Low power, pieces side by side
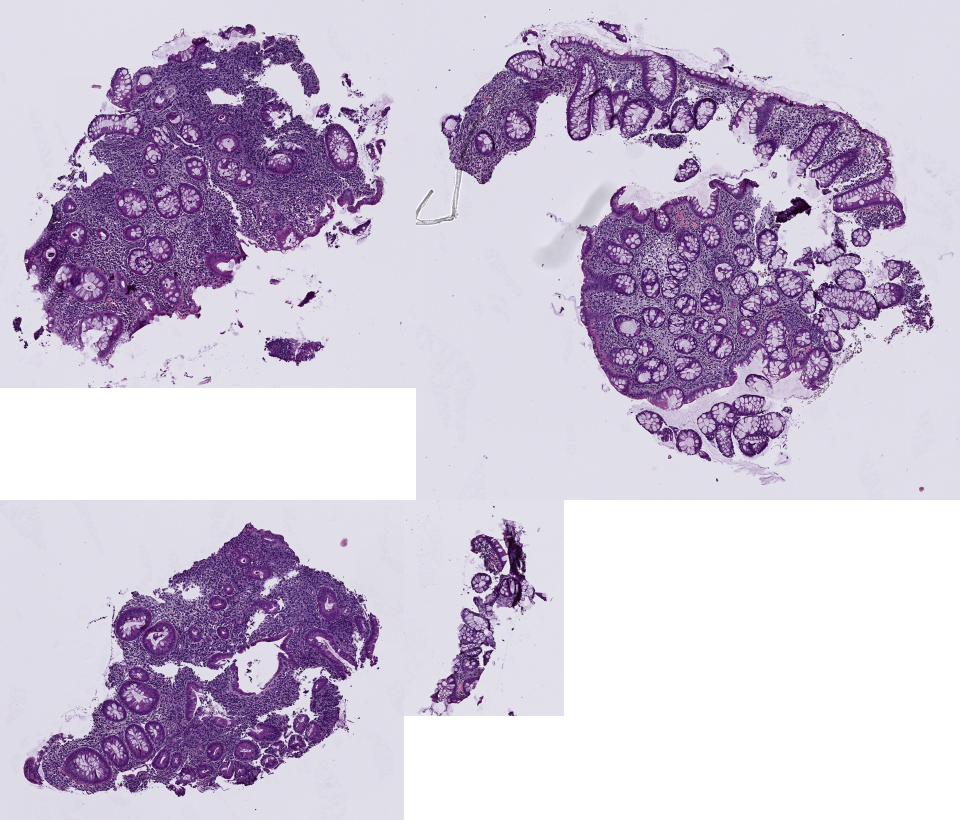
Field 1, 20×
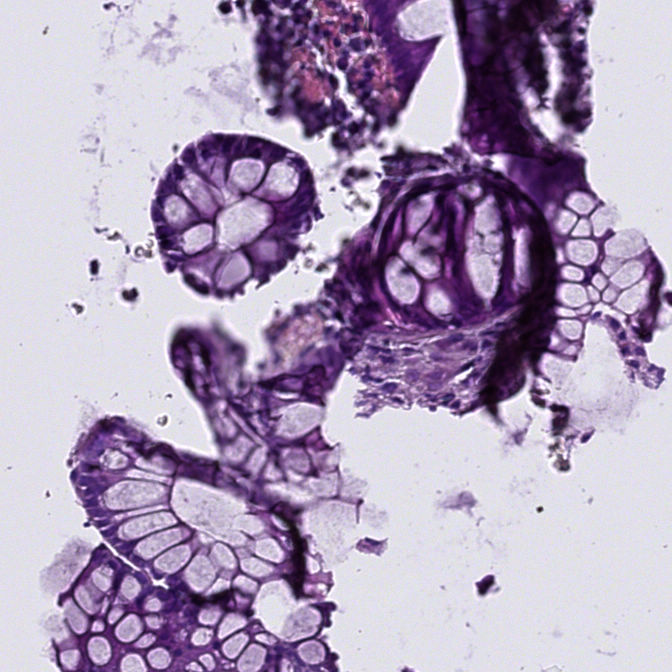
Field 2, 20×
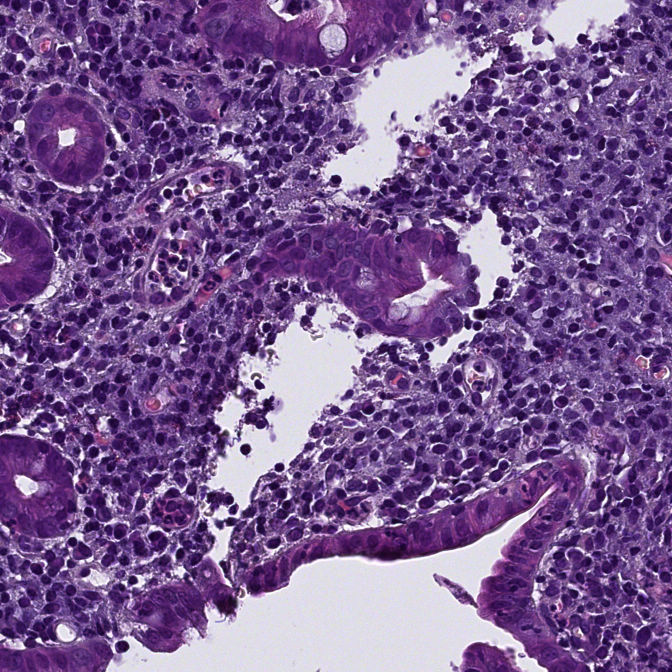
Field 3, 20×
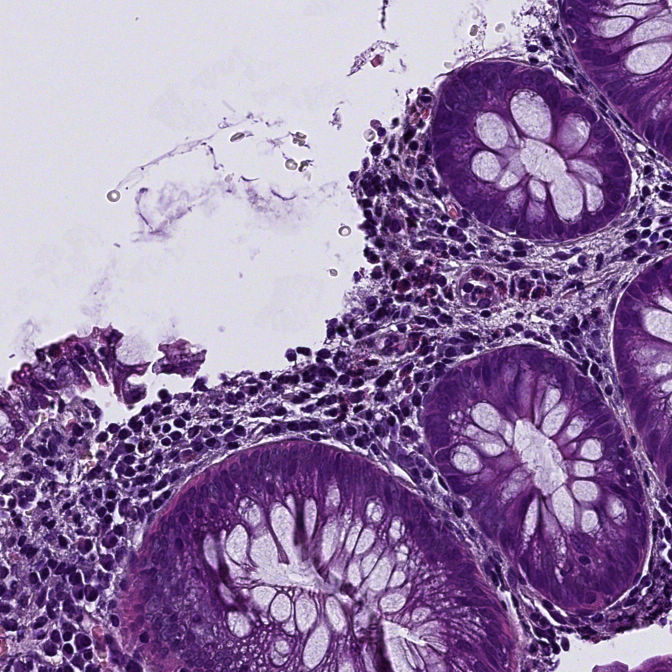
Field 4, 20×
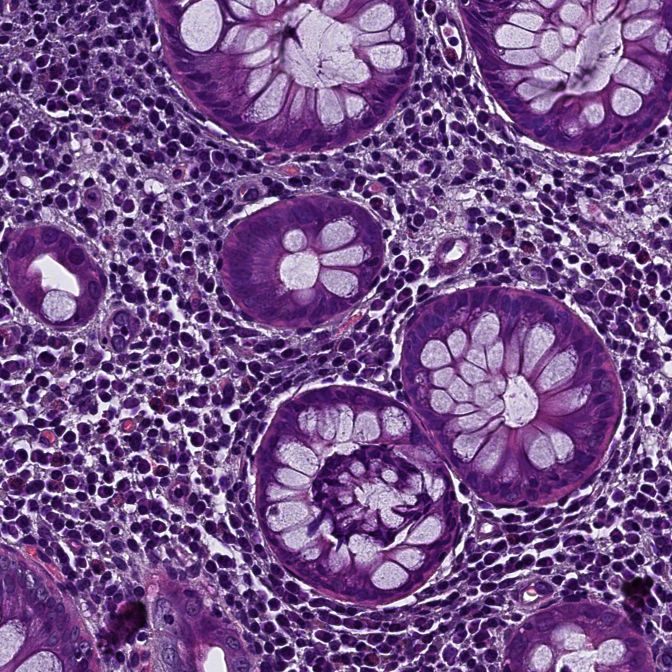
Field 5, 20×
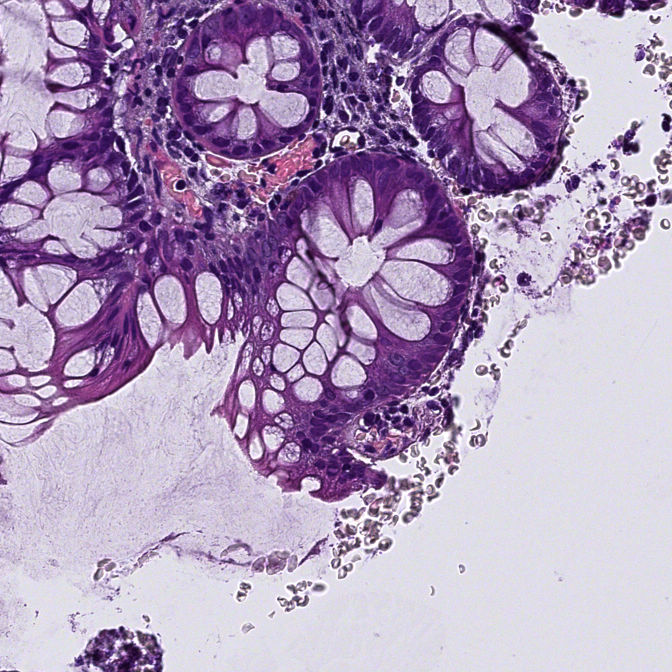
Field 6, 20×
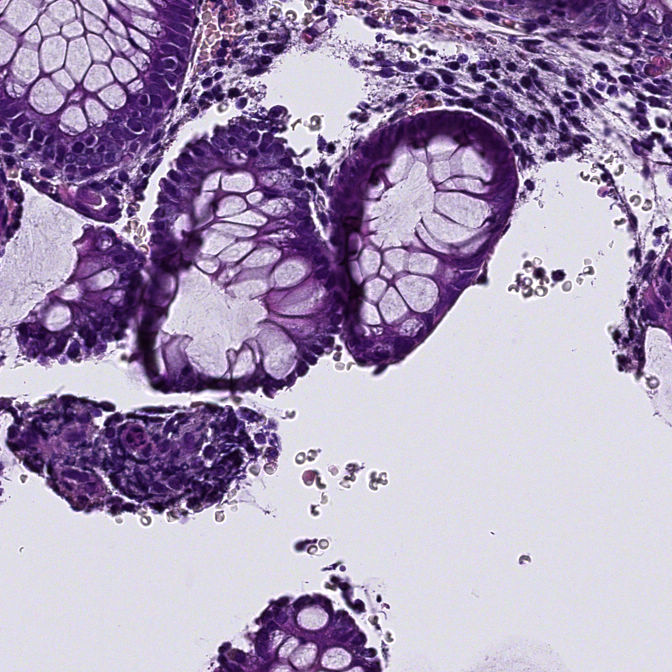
Endoscopic colon biopsy, H&E.
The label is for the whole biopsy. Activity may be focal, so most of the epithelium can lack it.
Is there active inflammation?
Inflammatory bowel disease, active.